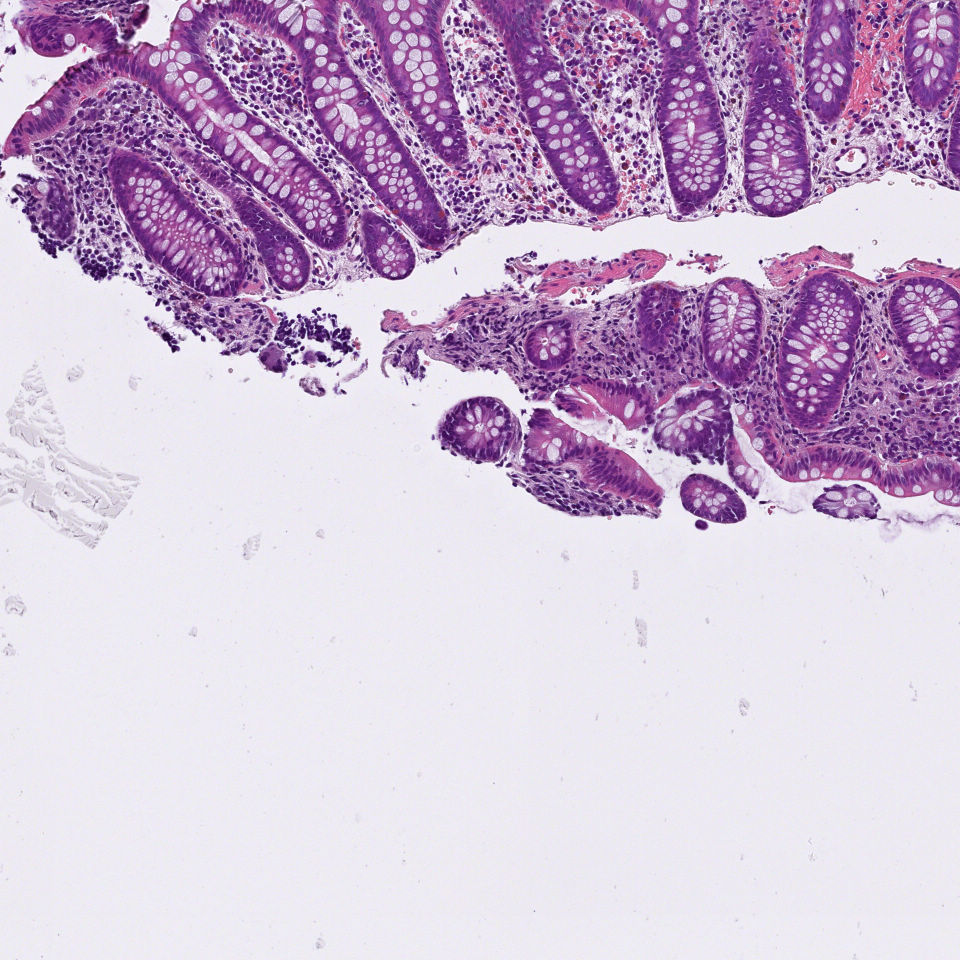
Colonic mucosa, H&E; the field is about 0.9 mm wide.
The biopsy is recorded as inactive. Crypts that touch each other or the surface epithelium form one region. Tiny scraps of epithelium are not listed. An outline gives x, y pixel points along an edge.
Epithelium:
21,0 14,24 35,52 58,58 81,45 83,52 89,48 94,53 71,66 25,108 5,144 0,142 0,165 10,157 26,157 35,142 63,126 84,96 112,79 130,79 152,90 202,144 281,208 310,241 325,250 340,249 349,222 331,181 291,141 249,112 210,62 206,50 210,31 219,22 237,22 282,41 295,53 310,111 322,132 382,203 432,249 450,236 432,187 351,67 339,42 342,6 348,4 375,36 386,75 423,139 443,161 459,166 467,161 469,143 442,38 443,18 453,0 186,0 169,38 160,45 121,40 115,27 102,18 75,19 36,8 81,0
470,0 505,44 521,107 561,186 587,211 609,214 621,198 619,179 541,36 553,0
592,0 635,17 657,39 663,65 656,120 668,184 679,211 696,212 718,194 729,163 720,103 699,43 700,0
742,0 757,24 748,43 743,186 754,210 779,218 798,211 812,191 807,132 795,102 794,71 767,23 778,0
857,0 809,3 803,57 805,99 815,115 828,123 842,115 856,82
953,2 924,3 912,12 906,25 904,76 911,95 923,107 937,106 955,83 959,8
959,97 952,116 951,137 947,156 947,165 954,176 959,180
29,182 23,194 45,226 61,238 70,236 77,221 73,202 63,184 56,178 38,178
117,154 109,166 113,193 148,256 209,296 226,299 241,292 249,268 236,243 160,167 129,152
182,150 181,157 230,202 241,222 254,235 258,251 272,279 286,291 301,289 309,280 311,260 297,237 232,182 213,160 199,152
368,213 363,217 364,253 379,276 391,281 407,278 417,262 411,244 385,218
271,342 266,349 261,351 258,357 267,369 275,372 283,372 286,369 287,363 291,359 290,355 287,354 287,358 285,360 282,360 280,358 282,352 277,350 274,347 274,344
569,315 540,323 529,332 525,339 525,352 537,367 551,371 564,366 572,358 575,328
554,400 556,409 582,420 595,419 606,412 630,430 650,433 660,449 688,457 693,464 700,461 697,454 711,463 714,458 721,464 725,462 735,485 751,498 760,493 764,477 744,454 737,428 782,480 789,483 821,478 834,480 836,483 825,487 812,504 816,512 829,517 875,520 881,509 878,499 857,483 848,486 837,483 842,480 868,482 895,498 931,492 938,503 959,508 959,467 954,463 928,458 905,465 886,465 865,452 831,445 787,452 780,448 771,423 759,405 740,401 733,407 718,391 700,389 675,396 672,392 654,393 644,386 583,375 572,380
668,282 650,282 638,305 638,333 644,347 652,351 666,346 679,322 681,294
725,277 711,286 700,318 701,352 711,374 724,384 743,381 758,359 765,312 750,282
832,271 802,284 781,340 778,386 789,419 806,431 822,428 837,408 863,319 860,301
914,274 890,296 891,326 913,369 940,381 959,369 959,293 937,277
439,428 444,444 471,460 492,463 521,451 533,470 571,464 594,486 653,512 661,509 663,489 634,459 570,426 549,408 537,409 523,433 501,400 477,396 453,408
682,483 681,502 691,514 719,524 734,524 745,517 744,502 724,482 707,474 693,474
Epithelium makes up about 45% of the tissue, in 20 regions, 9 cut by the border.